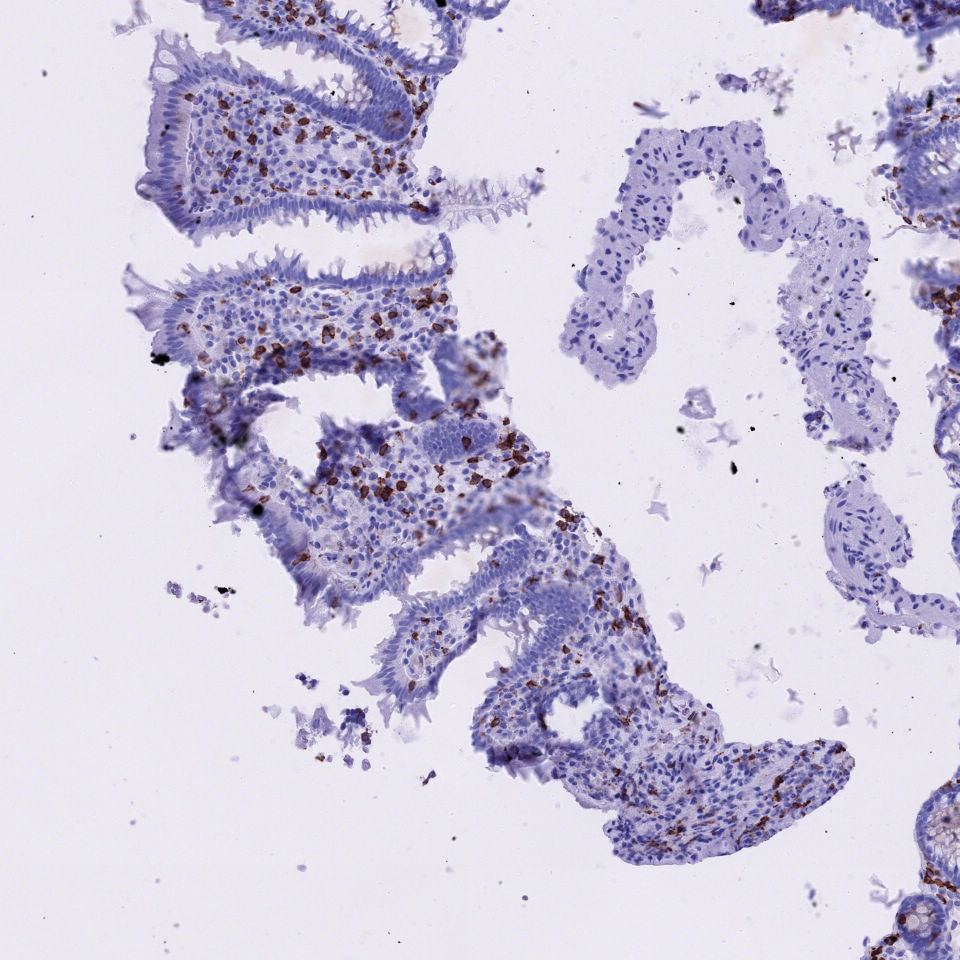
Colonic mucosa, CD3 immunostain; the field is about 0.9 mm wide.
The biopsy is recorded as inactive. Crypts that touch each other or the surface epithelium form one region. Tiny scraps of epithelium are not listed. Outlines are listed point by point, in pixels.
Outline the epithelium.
(158, 37) (148, 77) (153, 99) (144, 147) (147, 170) (139, 179) (136, 192) (158, 207) (167, 220) (194, 244) (199, 244) (205, 236) (216, 239) (222, 233) (234, 237) (243, 229) (253, 234) (255, 227) (267, 221) (284, 227) (300, 218) (308, 227) (312, 211) (317, 215) (323, 211) (327, 223) (334, 219) (340, 232) (361, 222) (368, 233) (371, 226) (377, 226) (375, 214) (383, 224) (387, 223) (388, 217) (394, 221) (403, 217) (421, 226) (432, 226) (442, 216) (443, 208) (437, 200) (425, 208) (380, 201) (351, 205) (325, 197) (292, 195) (257, 201) (230, 211) (198, 213) (186, 195) (186, 143) (191, 101) (195, 93) (208, 83) (220, 81) (248, 89) (267, 89) (336, 124) (363, 129) (385, 142) (397, 142) (409, 134) (415, 123) (415, 109) (408, 96) (371, 60) (334, 37) (309, 30) (282, 32) (266, 28) (241, 15) (231, 0) (186, 0) (199, 5) (207, 21) (219, 24) (215, 32) (219, 44) (233, 41) (239, 45) (253, 39) (264, 50) (279, 47) (285, 51) (290, 43) (294, 43) (298, 55) (312, 50) (312, 61) (336, 60) (349, 66) (353, 74) (351, 83) (346, 86) (344, 76) (337, 73) (330, 80) (336, 83) (335, 89) (330, 90) (321, 76) (311, 87) (300, 87) (290, 69) (284, 72) (280, 81) (267, 76) (240, 56) (236, 58) (237, 67) (226, 49) (198, 54) (185, 36) (162, 34)
(296, 0) (310, 6) (341, 33) (392, 59) (400, 67) (424, 75) (450, 71) (462, 55) (456, 28) (443, 3) (465, 14) (490, 19) (499, 15) (511, 1) (494, 0) (488, 5) (489, 0) (385, 0) (382, 10) (386, 20) (375, 29) (375, 24) (367, 24) (363, 16) (352, 21) (355, 9) (340, 17) (331, 0); excluding (406, 0) (409, 0) (412, 6) (417, 2) (424, 9) (434, 15) (430, 21) (430, 26) (433, 29) (435, 26) (439, 27) (434, 36) (437, 40) (441, 41) (440, 49) (443, 52) (442, 54) (436, 55) (434, 53) (435, 47) (433, 43) (423, 44) (422, 46) (427, 49) (427, 52) (419, 58) (416, 57) (416, 51) (412, 51) (409, 47) (399, 46) (402, 26) (396, 13)
(791, 14) (796, 18) (817, 12) (825, 13) (830, 19) (835, 19) (851, 8) (855, 13) (868, 14) (885, 28) (895, 28) (897, 25) (895, 15) (881, 0) (811, 0) (798, 6)
(959, 71) (952, 75) (945, 75) (942, 82) (927, 87) (920, 95) (909, 96) (906, 92) (900, 91) (892, 93) (886, 98) (886, 114) (895, 121) (920, 113) (949, 97) (959, 95)
(959, 121) (937, 125) (910, 138) (903, 151) (897, 184) (901, 199) (910, 209) (939, 209) (959, 202)
(959, 18) (943, 22) (937, 28) (920, 37) (916, 45) (920, 54) (930, 64) (933, 62) (936, 54) (934, 41) (946, 35) (950, 35) (955, 31) (957, 31) (959, 34)
(144, 282) (138, 290) (143, 302) (136, 314) (147, 331) (154, 334) (154, 359) (160, 366) (178, 363) (188, 370) (183, 389) (186, 419) (175, 439) (194, 457) (211, 462) (208, 481) (215, 485) (213, 499) (220, 503) (216, 511) (221, 520) (233, 523) (242, 516) (256, 523) (295, 583) (295, 603) (304, 608) (307, 619) (323, 621) (340, 616) (354, 620) (359, 615) (358, 606) (378, 600) (385, 592) (401, 603) (400, 610) (390, 616) (392, 634) (378, 644) (373, 656) (379, 669) (358, 683) (372, 696) (383, 695) (378, 706) (384, 718) (389, 720) (393, 712) (403, 718) (411, 716) (416, 723) (421, 716) (427, 718) (426, 701) (438, 695) (445, 670) (477, 642) (479, 635) (485, 636) (488, 627) (512, 639) (514, 647) (507, 651) (510, 663) (505, 666) (497, 662) (488, 673) (495, 683) (473, 713) (472, 744) (488, 756) (493, 766) (504, 768) (512, 778) (522, 777) (554, 755) (561, 739) (560, 731) (547, 721) (548, 716) (554, 715) (554, 701) (577, 709) (589, 699) (592, 703) (602, 699) (603, 686) (598, 679) (577, 678) (545, 695) (532, 710) (530, 732) (523, 738) (497, 739) (487, 731) (486, 721) (495, 698) (556, 651) (585, 617) (589, 598) (581, 588) (558, 583) (529, 585) (522, 592) (481, 609) (472, 621) (466, 641) (437, 666) (429, 679) (409, 678) (402, 664) (406, 638) (421, 619) (446, 616) (470, 606) (478, 597) (516, 577) (526, 566) (545, 530) (545, 520) (537, 506) (507, 497) (440, 533) (371, 588) (355, 587) (318, 563) (309, 535) (275, 502) (277, 470) (268, 448) (251, 427) (239, 394) (212, 364) (192, 333) (191, 321) (203, 297) (274, 278) (306, 287) (364, 290) (432, 285) (444, 279) (453, 267) (454, 252) (447, 235) (441, 233) (434, 242) (428, 238) (419, 241) (400, 265) (390, 261) (365, 265) (348, 278) (342, 275) (344, 262) (340, 259) (327, 272) (320, 268) (316, 276) (310, 277) (308, 262) (301, 259) (300, 253) (287, 257) (278, 247) (273, 258) (266, 255) (262, 266) (252, 252) (245, 261) (237, 261) (235, 268) (220, 264) (218, 271) (213, 267) (200, 271) (191, 264) (182, 272) (189, 280) (170, 281) (166, 289); excluding (491, 548) (491, 552) (486, 558) (478, 562) (477, 569) (471, 571) (467, 581) (453, 584) (457, 587) (456, 589) (452, 588) (444, 593) (435, 590) (419, 591) (414, 594) (408, 592) (409, 577) (416, 578) (423, 572) (422, 562) (425, 559) (434, 559) (438, 553) (447, 559) (450, 555) (455, 556) (456, 550) (469, 552) (471, 544) (477, 544) (483, 551) (488, 547)
(394, 374) (391, 382) (393, 404) (405, 419) (426, 425) (421, 435) (421, 447) (429, 460) (446, 465) (450, 461) (490, 449) (496, 444) (498, 435) (495, 426) (482, 421) (454, 418) (449, 414) (446, 403) (431, 394) (431, 388) (422, 383) (426, 373) (419, 361) (405, 363)
(913, 271) (913, 278) (928, 287) (959, 289) (958, 260) (951, 260) (945, 267) (939, 268) (938, 259) (933, 257) (927, 262) (920, 262)
(942, 324) (936, 337) (939, 345) (945, 351) (951, 367) (959, 371) (959, 345) (956, 343) (959, 339) (959, 314)
(959, 402) (941, 414) (935, 426) (934, 437) (936, 453) (943, 459) (959, 465)
(907, 897) (896, 914) (896, 926) (910, 949) (920, 959) (959, 959) (943, 943) (948, 914) (940, 901) (925, 893)
(958, 781) (932, 792) (917, 815) (915, 837) (927, 863) (959, 889)
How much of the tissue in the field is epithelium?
About 30%.